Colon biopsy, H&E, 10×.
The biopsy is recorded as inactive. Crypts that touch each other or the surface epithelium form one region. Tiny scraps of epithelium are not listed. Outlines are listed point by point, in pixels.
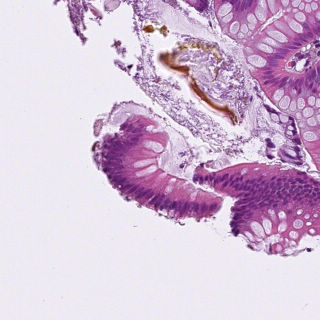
Epithelium:
(104, 141) (101, 164) (111, 184) (172, 219) (211, 217) (230, 197) (232, 233) (250, 244) (266, 244) (268, 251) (280, 254) (306, 235) (319, 236) (319, 180) (303, 170) (258, 162) (220, 169) (201, 163) (189, 180) (175, 177) (161, 166) (167, 133) (139, 114) (129, 116)
(213, 0) (220, 28) (244, 48) (250, 74) (273, 105) (284, 157) (298, 162) (305, 150) (319, 172) (319, 62) (302, 72) (288, 69) (292, 55) (319, 37) (319, 0)
Epithelium makes up about 50% of the tissue, in 2 regions, 2 cut by the border.